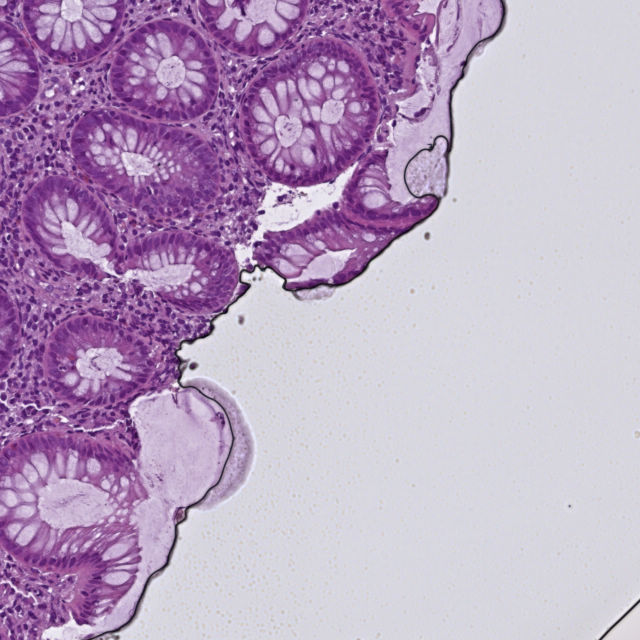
Colonic mucosa, H&E; the field is about 0.6 mm wide.
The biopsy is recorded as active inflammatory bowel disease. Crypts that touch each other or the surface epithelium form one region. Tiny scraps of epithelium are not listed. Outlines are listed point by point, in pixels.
Epithelium makes up about 50% of the tissue, in 12 regions, 6 cut by the border.
Epithelium:
0,21 0,118 28,107 36,98 42,77 40,65 31,46 17,29
0,16 21,5 36,45 50,58 74,65 110,47 127,6 126,0 0,0
72,134 80,169 148,215 179,217 203,209 218,195 216,154 195,133 100,109 88,113
141,26 119,48 110,84 122,102 144,114 188,122 214,101 218,65 195,29 173,19
198,0 208,32 226,49 251,58 282,46 309,9 309,0
329,37 312,39 267,68 240,104 240,133 250,156 268,177 292,188 320,184 347,170 378,123 380,102 368,68 354,47
383,0 388,12 419,47 431,45 432,34 438,24 438,19 434,14 423,9 423,4 427,0
24,202 25,229 40,254 71,278 127,280 194,314 222,309 233,296 238,262 219,244 164,231 124,247 104,205 66,177 49,177
439,201 433,195 395,199 387,156 378,152 353,174 338,202 288,230 267,233 254,258 297,291 325,284 322,278 303,278 319,257 349,250 331,278 340,286 362,275 410,226 428,219
0,287 1,374 8,368 16,354 20,342 20,333 22,327 16,307 9,295
53,334 45,358 47,382 73,405 115,404 141,390 153,375 147,343 118,324 79,316
27,435 0,454 0,542 25,565 74,576 63,620 94,626 140,570 133,516 149,493 137,455 111,433; excluding 42,491 59,481 90,484 106,495 111,511 89,524 56,527 42,517